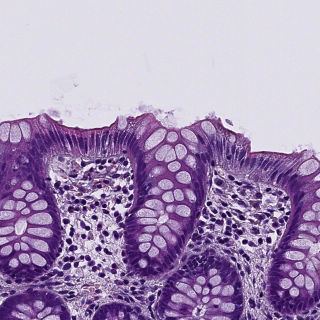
Colon biopsy, H&E, 10×.
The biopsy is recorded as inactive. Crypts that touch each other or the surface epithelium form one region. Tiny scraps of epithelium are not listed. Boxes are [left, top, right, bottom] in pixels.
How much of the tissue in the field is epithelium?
About 60%.
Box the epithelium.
[0, 113, 319, 315]
[156, 250, 246, 319]
[0, 290, 72, 319]
[93, 302, 147, 319]